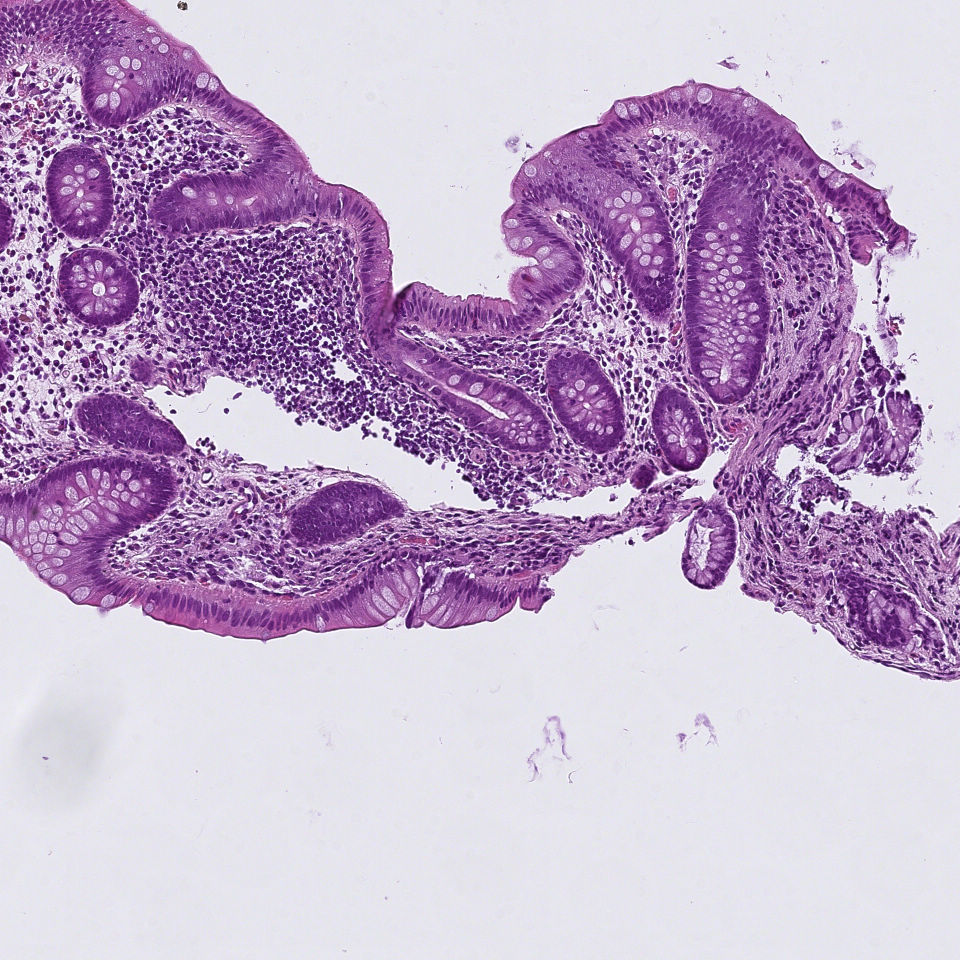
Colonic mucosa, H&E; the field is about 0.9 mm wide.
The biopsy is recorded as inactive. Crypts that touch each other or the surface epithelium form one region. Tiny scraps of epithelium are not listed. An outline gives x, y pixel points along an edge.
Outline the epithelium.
0,0 0,87 6,70 29,50 52,49 77,68 82,101 101,125 116,128 160,107 187,104 241,138 249,157 238,173 184,177 155,199 151,217 163,234 247,230 300,218 349,227 358,245 362,316 374,351 469,430 511,451 535,454 550,446 551,425 522,391 460,367 402,331 419,325 451,338 515,335 543,324 586,278 578,249 550,219 557,211 576,213 592,228 644,314 665,321 675,298 673,237 656,187 627,159 629,144 645,131 694,133 716,154 689,239 683,309 692,371 718,404 737,403 751,392 766,354 771,307 759,258 764,204 752,186 758,162 797,171 840,215 850,255 862,265 880,243 892,250 908,244 908,232 891,216 884,194 823,159 786,117 741,89 689,81 616,101 598,123 553,141 520,168 501,229 508,249 530,262 513,275 509,298 448,296 419,282 394,292 389,229 378,208 350,187 324,183 294,140 231,93 195,49 125,0
0,197 0,253 9,243 13,230 10,209
73,145 51,163 45,183 53,219 67,234 87,240 98,237 110,224 113,181 103,156 90,147
65,259 58,273 58,290 76,318 93,327 113,327 132,316 139,302 139,287 117,257 99,249 83,249
137,358 129,364 129,372 134,381 140,385 143,385 153,379 153,368 147,360
565,348 547,369 553,409 576,442 595,452 607,452 625,436 624,405 595,360 584,352
872,345 862,353 855,394 836,414 815,459 837,477 849,471 882,477 905,468 922,428 920,406 908,389 896,389 907,378 904,365 892,358 885,365
0,483 0,540 50,587 78,605 107,612 129,604 155,620 191,623 192,630 268,641 304,630 367,629 401,613 412,628 455,629 496,621 516,604 537,611 552,597 537,577 474,578 448,571 430,552 396,550 343,589 291,603 231,590 145,583 113,571 108,550 175,499 178,482 171,470 123,456 96,457 29,484
76,411 77,422 83,431 112,445 125,445 154,455 170,456 180,453 186,445 186,440 174,425 124,396 101,394 91,397
402,506 395,497 373,484 342,481 308,498 293,513 290,530 304,545 331,545 348,541 398,515
647,464 642,464 638,466 630,476 630,483 636,489 644,490 648,488 656,478 656,471
668,387 655,400 651,415 653,431 668,462 680,471 693,471 700,468 708,455 708,437 693,403 680,391
718,502 705,503 690,521 682,554 686,579 706,590 725,579 737,548 736,525
839,577 850,620 872,642 905,652 940,654 944,650 941,627 911,597 853,571
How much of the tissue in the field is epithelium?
About 45%.